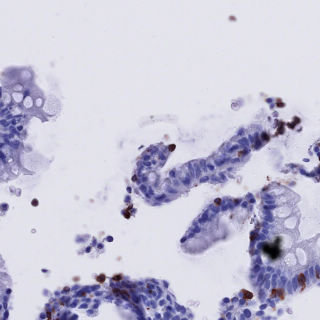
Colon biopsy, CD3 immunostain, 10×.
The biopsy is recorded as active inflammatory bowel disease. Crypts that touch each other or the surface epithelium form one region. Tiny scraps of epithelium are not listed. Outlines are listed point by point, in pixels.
Epithelium:
(26, 66) (14, 66) (1, 74) (0, 181) (25, 170) (25, 155) (33, 151) (26, 143) (33, 119) (46, 122) (51, 117) (45, 110) (46, 96) (36, 82) (35, 72)
(272, 133) (267, 131) (261, 134) (257, 127) (244, 127) (209, 156) (189, 160) (164, 173) (161, 170) (172, 155) (173, 148) (164, 144) (152, 145) (138, 158) (133, 181) (150, 203) (160, 205) (172, 202) (201, 184) (225, 182) (253, 152) (269, 142)
(253, 201) (249, 198) (236, 197) (215, 200) (196, 218) (182, 238) (181, 245) (184, 250) (190, 254) (200, 254) (218, 242) (228, 239) (232, 233) (223, 221) (223, 217) (227, 216) (230, 222) (243, 226) (254, 214)
(291, 179) (271, 181) (261, 190) (259, 219) (249, 235) (249, 282) (261, 298) (272, 301) (319, 284) (318, 239) (297, 242) (300, 217) (295, 209) (300, 196)
(1, 258) (0, 258) (0, 314) (6, 308) (11, 296) (11, 279) (6, 270) (5, 264)
(118, 281) (112, 288) (110, 295) (118, 313) (124, 319) (147, 319) (141, 298) (136, 292) (127, 287) (123, 281)
Epithelium makes up about 50% of the tissue, in 6 regions, 4 cut by the border.